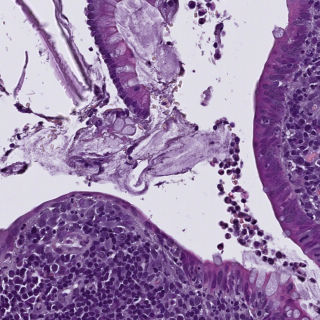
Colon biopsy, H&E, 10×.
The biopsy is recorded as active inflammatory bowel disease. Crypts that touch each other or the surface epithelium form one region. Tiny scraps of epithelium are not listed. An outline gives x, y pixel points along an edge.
Epithelium:
87,0 88,28 124,103 123,108 110,109 96,122 95,134 132,137 146,133 152,123 152,96 147,82 142,80 140,65 116,26 116,9 127,0
143,0 154,7 170,27 173,24 180,8 179,0
286,0 288,22 274,32 274,45 255,90 252,147 263,190 283,232 319,268 319,224 293,194 282,165 285,102 309,33 314,0
0,229 0,259 14,246 20,227 45,209 70,201 110,203 126,211 162,241 164,248 179,262 189,281 212,291 241,298 260,319 319,319 319,317 311,315 302,304 302,297 288,271 284,269 267,271 261,268 247,267 232,260 202,259 163,232 138,208 124,199 107,193 70,192 40,204 18,218 9,227
Epithelium makes up about 25% of the tissue, in 4 regions, 4 cut by the border.